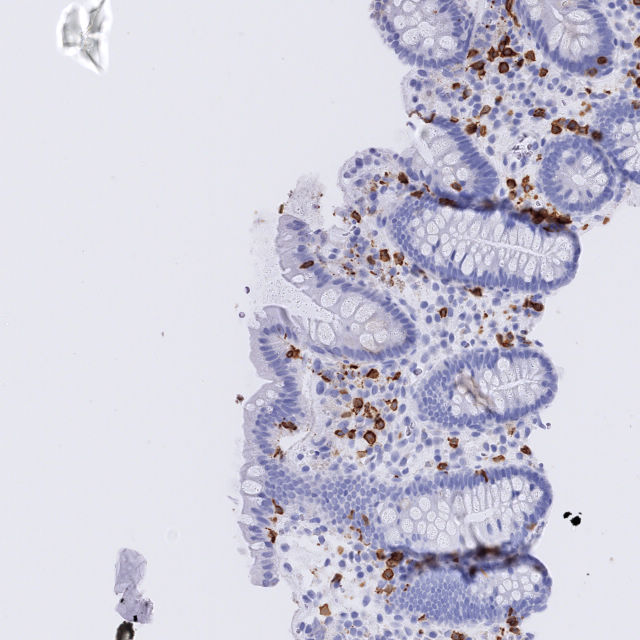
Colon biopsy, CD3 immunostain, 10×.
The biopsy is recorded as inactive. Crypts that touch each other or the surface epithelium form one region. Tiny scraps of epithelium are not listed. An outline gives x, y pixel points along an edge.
Epithelium:
(373, 0) (371, 18) (402, 61) (426, 70) (450, 69) (465, 61) (470, 49) (466, 0)
(379, 153) (379, 162) (396, 165) (426, 187) (395, 206) (385, 220) (390, 239) (425, 270) (447, 283) (512, 293) (555, 291) (576, 275) (581, 254) (577, 234) (541, 211) (504, 198) (500, 174) (456, 119) (437, 112) (422, 118) (435, 140) (445, 143) (431, 163) (414, 148)
(516, 0) (516, 14) (554, 64) (581, 77) (599, 79) (610, 71) (615, 35) (592, 0)
(639, 102) (597, 107) (593, 139) (568, 135) (548, 145) (538, 174) (555, 207) (577, 214) (597, 211) (611, 199) (617, 172) (639, 185)
(284, 214) (275, 241) (284, 279) (338, 320) (328, 324) (333, 339) (327, 343) (302, 317) (271, 305) (249, 331) (250, 358) (267, 381) (244, 410) (241, 481) (258, 489) (241, 494) (249, 521) (239, 526) (254, 559) (253, 584) (277, 585) (275, 526) (290, 508) (311, 509) (371, 548) (427, 559) (388, 597) (392, 615) (460, 628) (516, 624) (541, 611) (552, 581) (535, 556) (522, 552) (552, 505) (550, 484) (539, 473) (509, 465) (390, 484) (360, 475) (302, 474) (290, 466) (280, 440) (312, 418) (300, 352) (382, 362) (414, 347) (418, 329) (387, 294) (330, 271) (310, 225); excluding (512, 513) (508, 534) (498, 544) (485, 543) (477, 534) (475, 525) (470, 523) (467, 526) (469, 535) (460, 534) (457, 538) (458, 546) (456, 548) (432, 547) (433, 541) (428, 533) (430, 523) (428, 517) (431, 513) (437, 514) (439, 512) (441, 502) (448, 506) (448, 514) (459, 523) (462, 523) (468, 514) (465, 502) (466, 495) (472, 502) (481, 501) (486, 505) (497, 503)
(558, 376) (535, 349) (473, 349) (440, 364) (413, 402) (419, 419) (440, 430) (478, 430) (537, 414) (554, 399)
Epithelium makes up about 55% of the tissue, in 6 regions, 3 cut by the border.